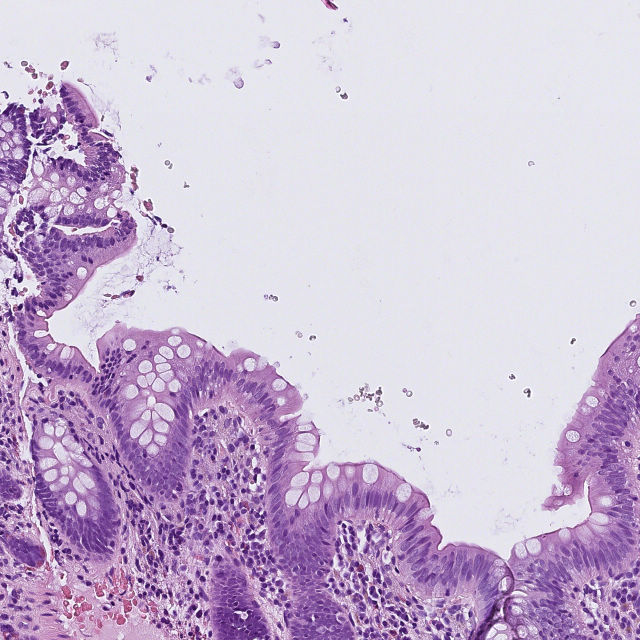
Colonic mucosa, H&E; the field is about 0.6 mm wide.
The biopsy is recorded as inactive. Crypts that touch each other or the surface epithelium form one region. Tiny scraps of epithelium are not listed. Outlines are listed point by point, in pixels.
Epithelium makes up about 55% of the tissue, in 5 regions, 3 cut by the border.
Epithelium:
(0, 112) (0, 243) (10, 207) (26, 190) (12, 233) (24, 240) (39, 291) (15, 314) (20, 351) (33, 369) (88, 400) (136, 478) (164, 502) (186, 487) (193, 415) (231, 402) (250, 418) (265, 458) (268, 536) (294, 598) (288, 639) (356, 639) (327, 585) (338, 526) (348, 520) (392, 530) (401, 572) (420, 596) (471, 597) (470, 639) (595, 639) (574, 602) (575, 585) (623, 570) (638, 540) (626, 448) (639, 433) (639, 316) (601, 357) (559, 441) (564, 491) (546, 505) (555, 510) (585, 496) (588, 517) (507, 559) (476, 545) (442, 546) (426, 495) (379, 464) (369, 481) (365, 462) (309, 466) (299, 448) (301, 395) (259, 355) (225, 355) (183, 329) (121, 325) (97, 341) (95, 367) (79, 348) (56, 341) (48, 320) (137, 240) (135, 220) (113, 198) (124, 170) (87, 98) (69, 82) (54, 111) (27, 114) (11, 105); excluding (66, 123) (69, 123) (72, 126) (73, 131) (77, 134) (77, 143) (75, 147) (85, 156) (84, 165) (79, 164) (71, 158) (65, 158) (62, 156) (55, 158) (48, 153) (51, 149) (51, 145) (57, 140) (65, 142) (69, 137) (61, 132)
(0, 471) (0, 496) (3, 500) (20, 498) (22, 492) (19, 486) (14, 482) (11, 476) (4, 470)
(46, 414) (33, 423) (35, 495) (71, 544) (94, 566) (106, 566) (121, 542) (112, 488) (76, 423) (66, 414)
(5, 538) (5, 545) (15, 558) (32, 569) (43, 564) (46, 553) (39, 542) (33, 538) (8, 535)
(218, 559) (213, 565) (210, 581) (211, 622) (216, 639) (272, 639) (269, 623) (242, 568) (234, 562)